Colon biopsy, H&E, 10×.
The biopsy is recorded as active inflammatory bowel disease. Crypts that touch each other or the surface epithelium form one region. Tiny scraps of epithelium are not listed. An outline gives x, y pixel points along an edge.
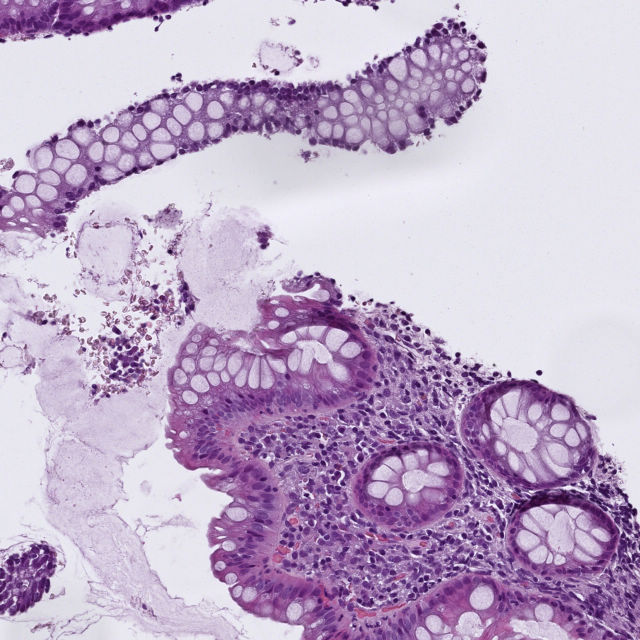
Epithelium makes up about 45% of the tissue, in 6 regions, 4 cut by the border.
Epithelium:
486,58 459,24 436,25 347,83 193,82 121,112 101,130 80,121 34,151 32,171 0,185 0,234 63,233 77,204 101,187 236,134 305,134 352,152 366,143 403,150 437,121 462,117 485,80
0,38 53,30 92,33 207,0 0,0
180,345 167,375 166,435 180,464 207,469 206,484 231,498 209,526 211,569 246,612 301,626 302,639 542,639 516,631 516,621 543,630 555,625 564,639 632,639 566,598 482,575 454,579 381,623 351,623 323,587 271,567 283,497 266,467 236,445 251,422 328,411 370,390 375,355 343,310 336,283 300,271 282,283 286,295 258,304 251,330 224,335 199,324
503,381 468,404 460,430 495,474 537,492 509,520 509,548 540,576 594,577 613,557 618,529 589,502 552,492 592,466 597,451 591,427 568,396 534,380
438,444 409,442 374,456 353,486 362,511 400,532 439,519 458,499 464,473 453,453
54,548 45,542 34,543 28,551 14,553 0,568 0,616 26,613 50,591 58,565